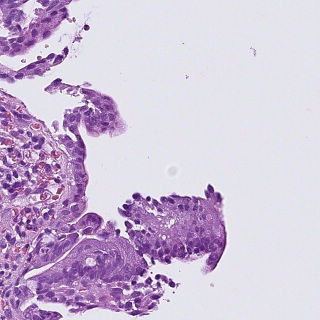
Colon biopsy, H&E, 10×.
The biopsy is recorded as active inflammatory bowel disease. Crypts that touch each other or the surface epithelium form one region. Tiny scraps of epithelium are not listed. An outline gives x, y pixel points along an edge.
Epithelium:
(70, 51) (67, 47) (65, 47) (59, 54) (52, 52) (45, 57) (39, 55) (34, 62) (19, 70) (13, 70) (0, 62) (0, 79) (7, 82) (22, 80) (24, 78) (33, 79) (36, 76) (41, 77) (52, 67) (62, 63)
(0, 56) (22, 55) (39, 40) (48, 38) (69, 18) (68, 5) (79, 0) (36, 0) (40, 6) (35, 8) (36, 18) (30, 23) (23, 9) (30, 0) (0, 0) (0, 12) (9, 32) (7, 37) (0, 37)
(57, 78) (46, 92) (82, 95) (81, 106) (63, 123) (69, 192) (34, 248) (20, 258) (21, 277) (11, 301) (20, 319) (63, 317) (40, 308) (38, 302) (65, 305) (73, 314) (98, 308) (133, 317) (149, 315) (158, 309) (165, 292) (163, 280) (148, 275) (149, 261) (168, 264) (207, 255) (209, 268) (218, 265) (227, 245) (223, 196) (210, 184) (203, 197) (173, 193) (156, 199) (134, 192) (117, 209) (124, 218) (125, 237) (114, 222) (88, 212) (87, 150) (79, 127) (94, 136) (121, 128) (120, 115) (111, 96) (97, 92) (90, 82) (73, 85)
Epithelium makes up about 60% of the tissue, in 3 regions, 3 cut by the border.